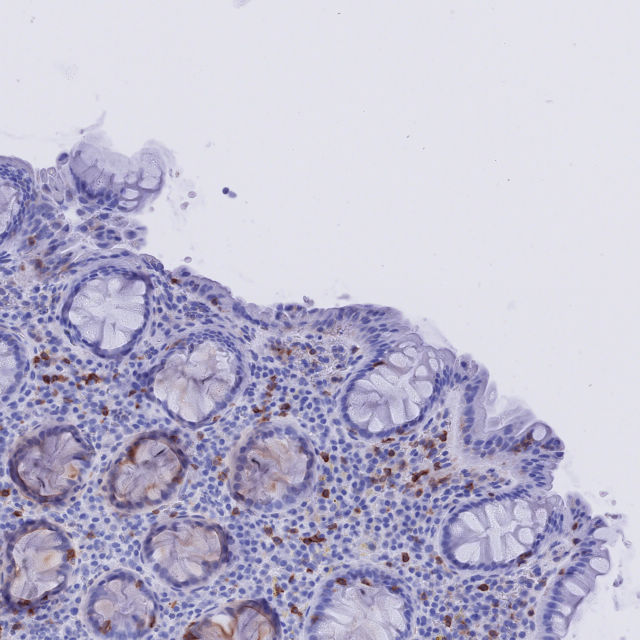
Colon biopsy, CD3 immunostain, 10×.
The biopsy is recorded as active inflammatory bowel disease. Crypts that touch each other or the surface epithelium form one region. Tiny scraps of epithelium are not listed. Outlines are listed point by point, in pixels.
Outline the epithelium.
0,155 0,247 14,242 37,281 82,274 64,300 60,320 73,341 98,357 123,358 148,329 153,282 127,267 139,264 266,331 301,327 355,342 364,362 343,392 340,415 361,438 406,434 457,393 461,456 471,463 498,464 519,484 463,504 451,514 441,532 442,552 461,570 496,572 522,566 554,538 579,534 576,554 541,602 534,639 567,636 580,607 596,590 597,579 612,567 609,548 617,542 617,529 593,514 582,499 553,490 562,441 521,406 494,415 496,389 483,366 468,355 426,342 390,306 367,302 309,308 295,301 265,306 235,296 187,264 166,268 141,251 147,230 134,216 164,186 166,166 156,155 142,153 121,171 108,168 103,152 85,143 69,155 65,167 36,169 16,156
1,329 0,408 16,394 26,374 26,353 22,344
215,329 198,329 175,340 142,378 147,399 189,428 217,418 237,398 247,377 242,349
71,425 50,425 25,437 9,460 14,482 42,504 66,501 81,486 92,465 91,446
175,435 154,431 138,436 117,457 107,476 109,500 116,508 130,512 151,509 174,496 188,467
292,424 256,429 239,448 232,468 231,490 244,506 260,512 282,510 310,490 315,476 314,453 307,438
45,518 25,521 7,541 2,594 14,612 40,610 66,588 75,561 71,542
117,571 92,589 85,605 85,617 101,639 141,639 154,623 157,601 142,580 128,571
155,525 143,551 154,573 170,586 200,585 236,558 231,535 216,523 183,517
282,628 269,603 254,598 209,612 182,639 282,639
414,602 388,571 370,565 352,568 324,584 305,629 306,637 408,639 414,628
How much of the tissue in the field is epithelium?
About 50%.